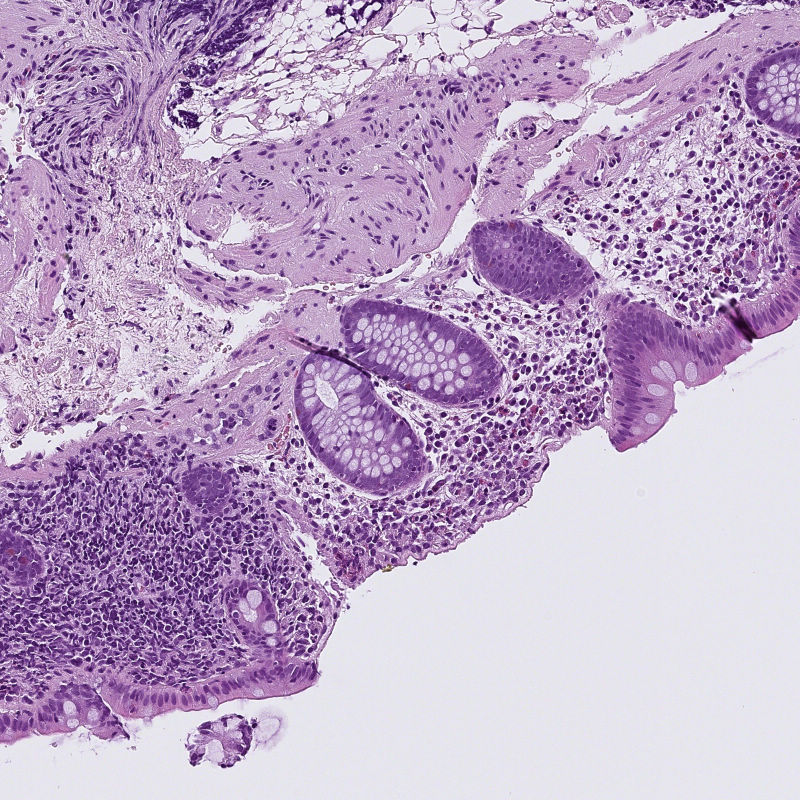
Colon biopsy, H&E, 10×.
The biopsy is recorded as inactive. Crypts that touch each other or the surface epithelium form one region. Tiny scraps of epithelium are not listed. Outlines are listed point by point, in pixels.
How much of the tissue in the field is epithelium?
About 15%.
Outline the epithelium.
760,60 750,70 745,92 746,102 763,122 799,138 799,48
472,229 469,242 484,278 520,299 542,303 578,297 593,283 594,272 588,262 562,238 520,219 492,219
799,203 785,234 787,277 756,300 732,304 709,329 683,327 664,313 619,298 608,315 605,335 614,371 608,437 616,450 637,447 665,425 675,404 676,382 693,387 714,379 750,351 754,340 783,331 799,318
361,298 341,319 356,361 314,350 297,373 293,404 304,436 331,474 384,495 417,484 434,465 409,424 376,393 369,372 429,402 457,407 492,395 503,371 479,336 444,317
190,466 182,476 182,492 185,498 205,514 220,512 227,504 231,488 229,476 205,464
320,673 314,663 289,654 285,628 268,592 248,579 237,579 226,589 226,609 255,655 251,667 183,690 135,686 117,676 106,676 97,688 70,683 31,708 0,713 0,744 67,734 79,727 111,741 123,733 116,713 129,720 150,720 176,710 212,711 234,700 283,698 312,687
4,531 0,534 0,566 16,581 28,586 43,572 43,560 27,540
260,723 238,713 201,723 195,734 189,733 184,747 189,753 189,764 195,767 202,761 209,761 222,769 233,767 245,759